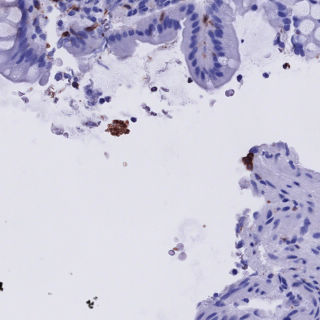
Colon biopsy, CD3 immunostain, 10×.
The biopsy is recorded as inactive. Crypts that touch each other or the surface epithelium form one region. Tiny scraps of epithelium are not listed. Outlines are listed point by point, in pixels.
Epithelium:
(0, 0) (0, 74) (15, 84) (46, 84) (53, 62) (31, 36) (27, 1)
(319, 0) (207, 0) (203, 7) (187, 3) (119, 29) (71, 24) (57, 45) (75, 58) (111, 54) (124, 60) (140, 44) (179, 41) (190, 78) (211, 92) (225, 85) (242, 63) (234, 23) (250, 12) (262, 14) (281, 46) (293, 25) (292, 50) (308, 61) (318, 59)
Epithelium makes up about 30% of the tissue, in 2 regions, 2 cut by the border.